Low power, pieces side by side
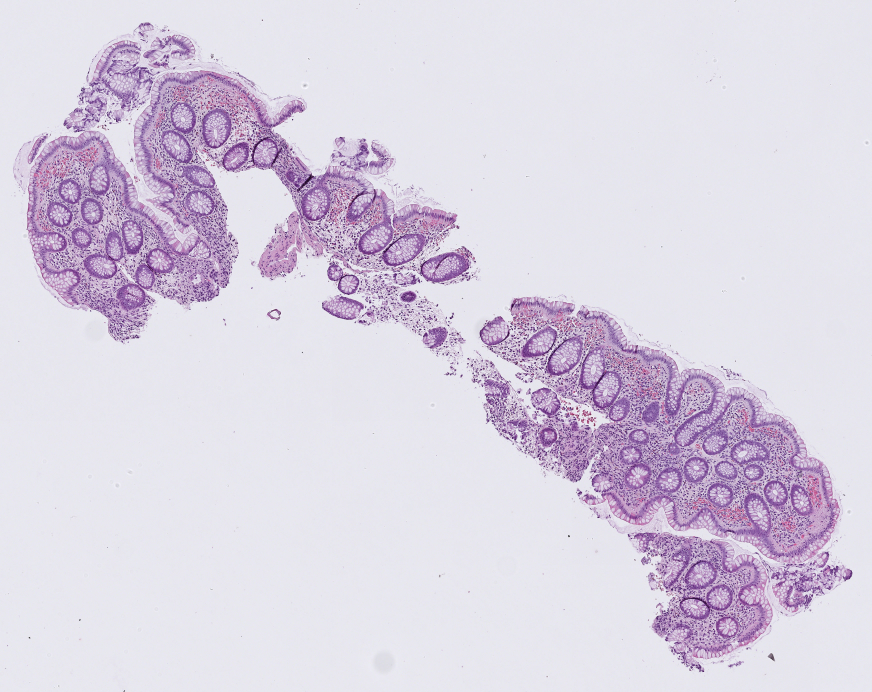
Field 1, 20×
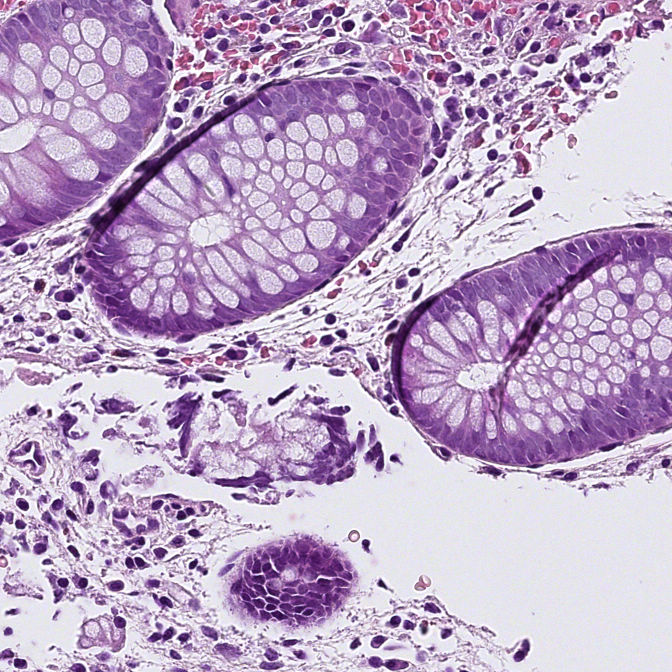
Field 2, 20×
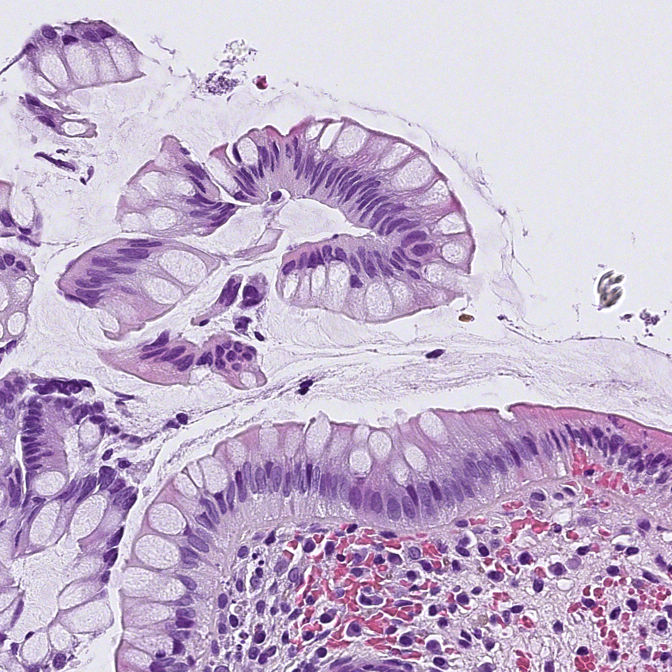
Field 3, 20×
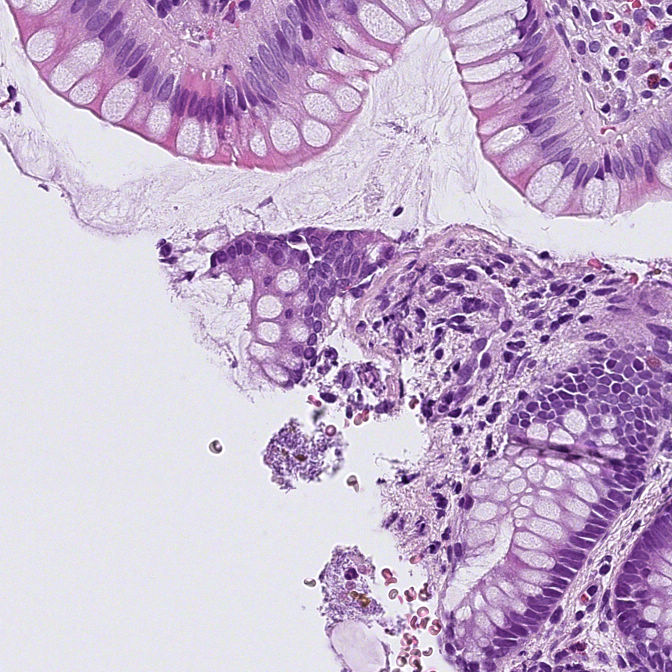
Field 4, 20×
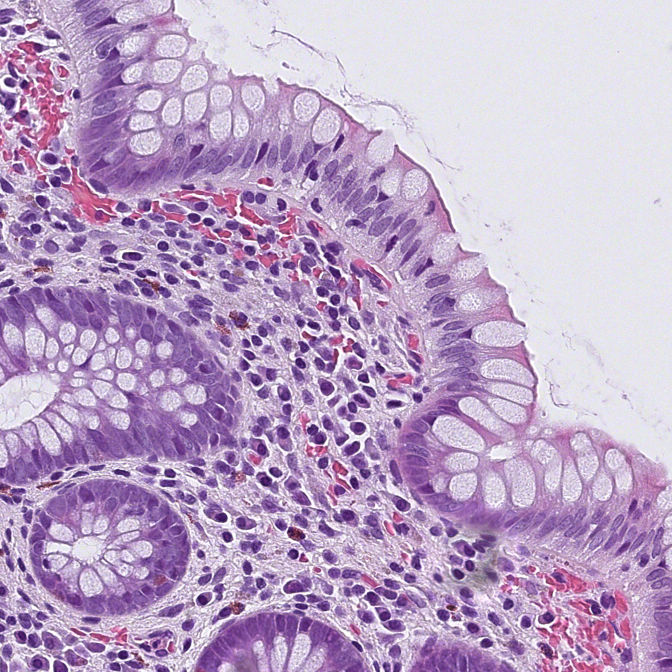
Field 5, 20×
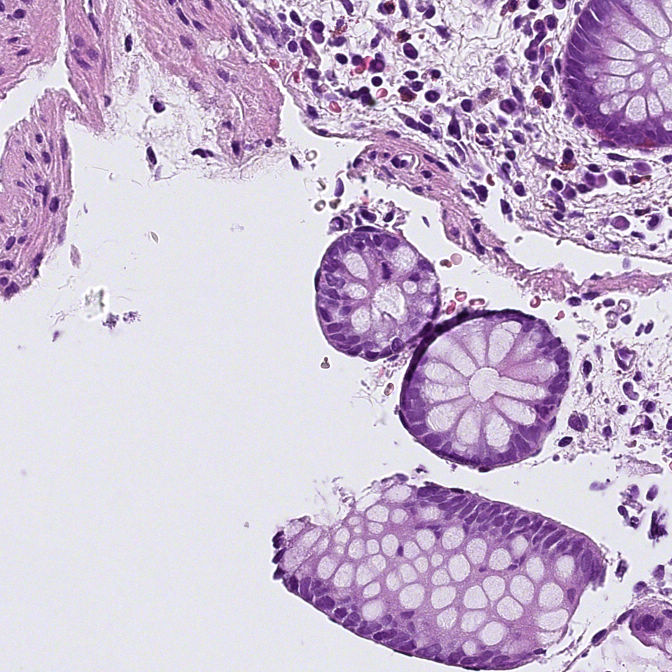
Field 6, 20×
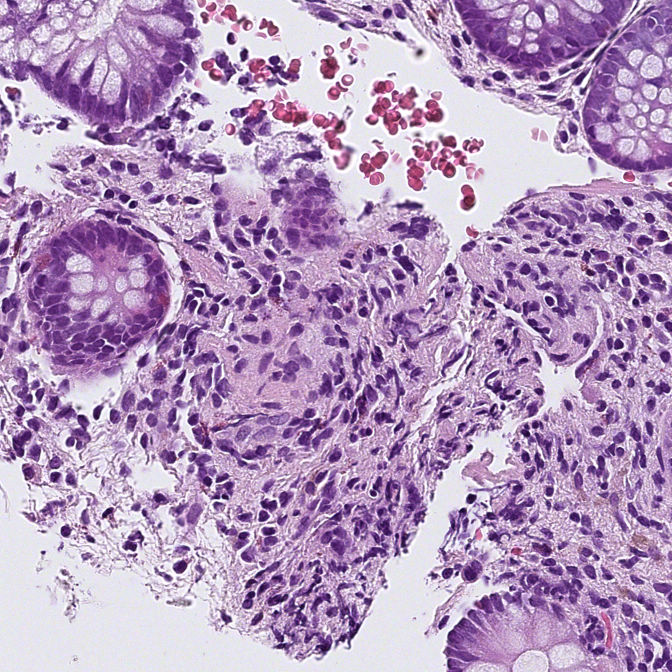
Endoscopic colon biopsy, H&E.
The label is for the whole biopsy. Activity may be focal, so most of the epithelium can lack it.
No active colitis: no neutrophils within the epithelium.